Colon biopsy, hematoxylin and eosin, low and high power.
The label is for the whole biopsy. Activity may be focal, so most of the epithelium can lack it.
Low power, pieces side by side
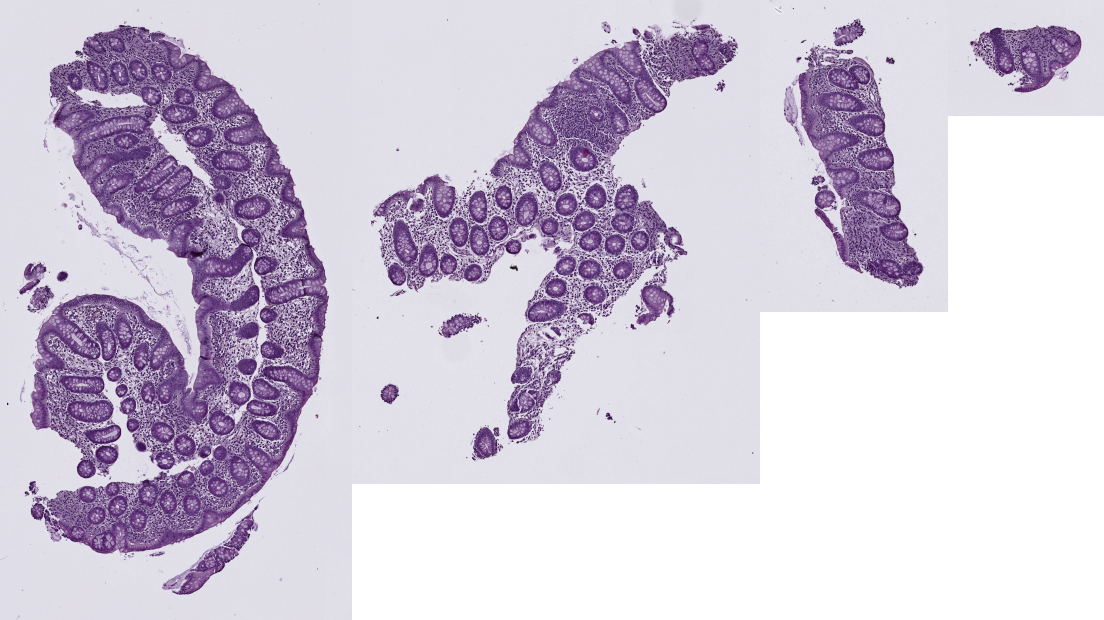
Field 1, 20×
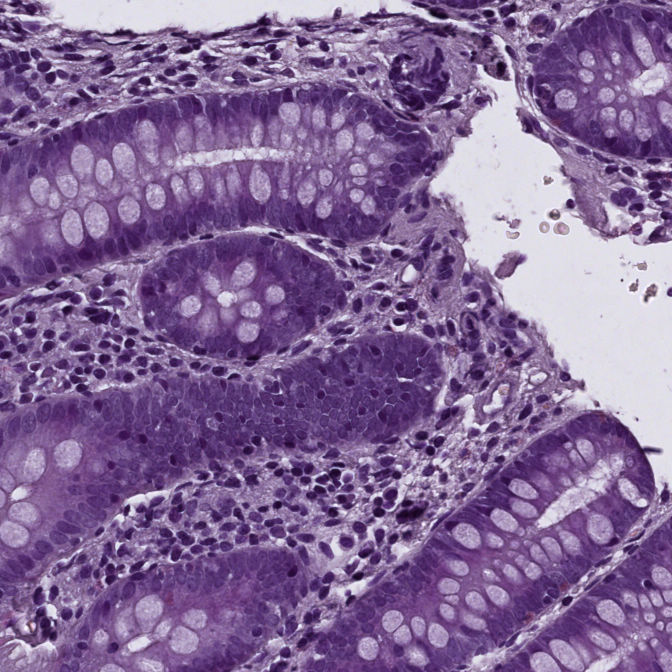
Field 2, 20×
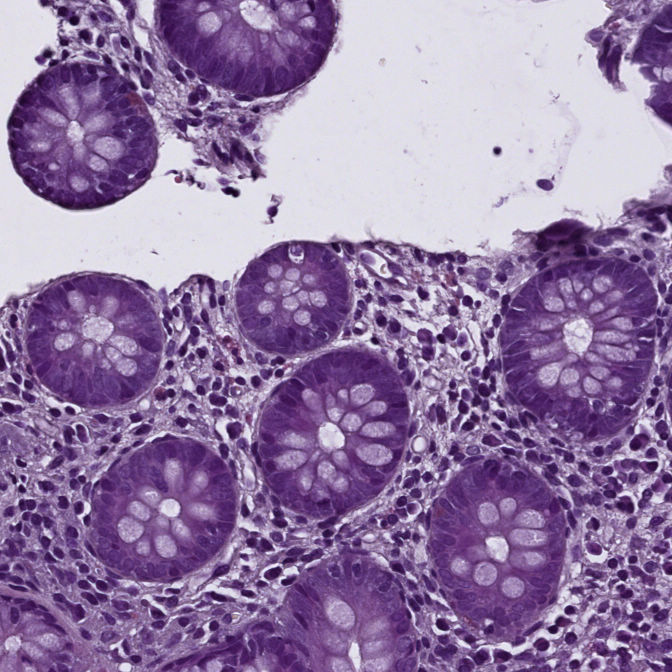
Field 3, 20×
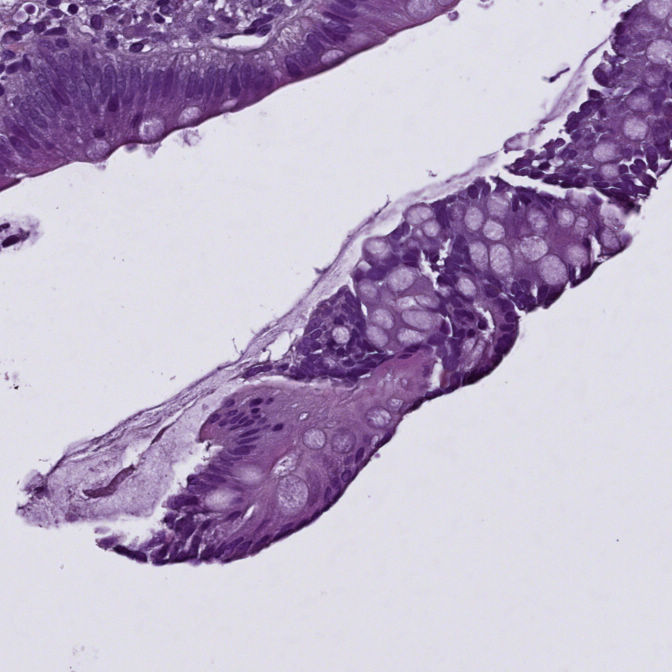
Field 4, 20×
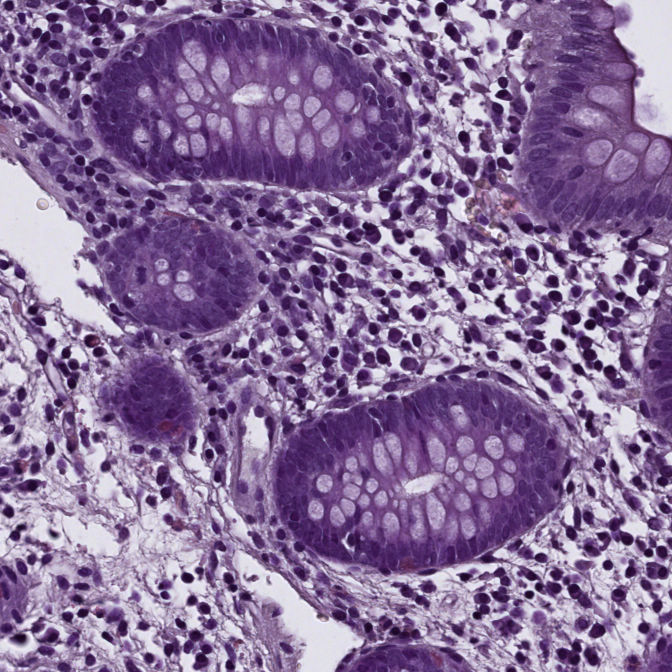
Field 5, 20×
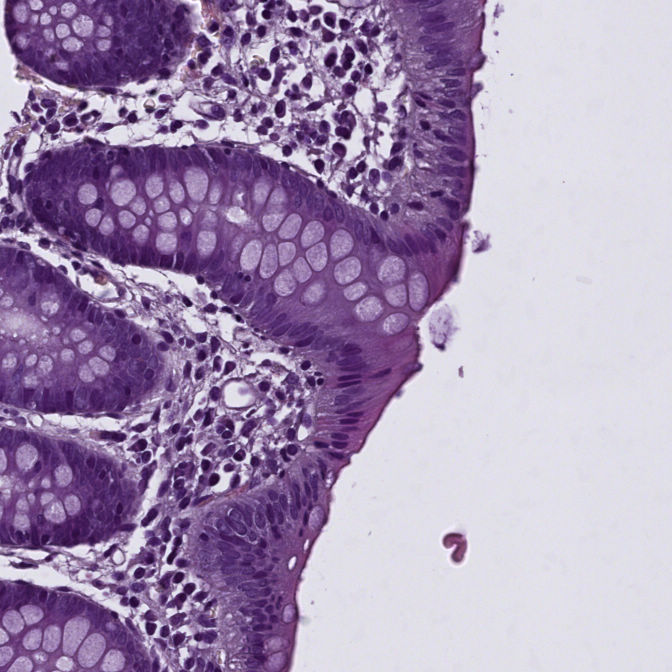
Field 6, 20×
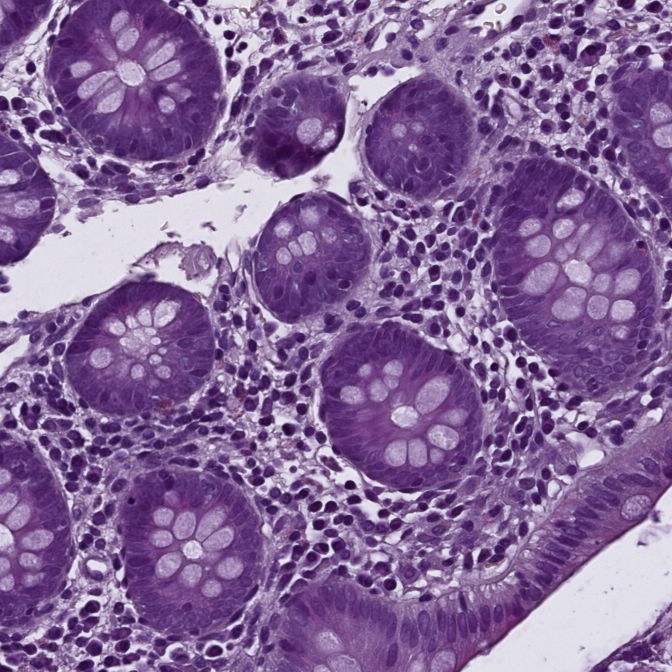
Colonic mucosa without active inflammation.